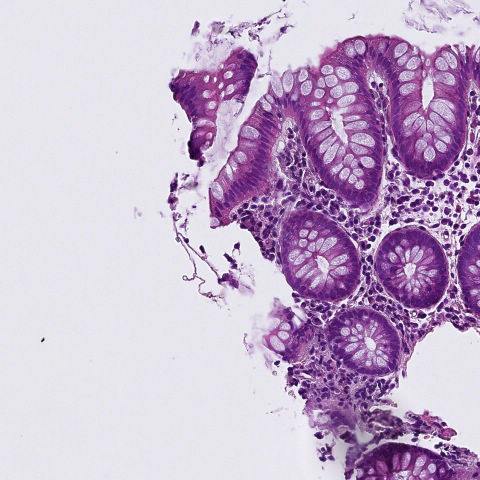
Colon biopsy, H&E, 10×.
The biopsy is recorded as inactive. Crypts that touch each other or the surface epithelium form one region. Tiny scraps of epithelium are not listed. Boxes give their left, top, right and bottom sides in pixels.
Epithelium:
left=170, top=47, right=258, bottom=163
left=207, top=34, right=479, bottom=226
left=279, top=209, right=362, bottom=302
left=375, top=227, right=449, bottom=310
left=457, top=224, right=479, bottom=317
left=264, top=305, right=311, bottom=361
left=327, top=308, right=402, bottom=377
left=356, top=443, right=454, bottom=479
Epithelium makes up about 50% of the tissue, in 8 regions, 3 cut by the border.